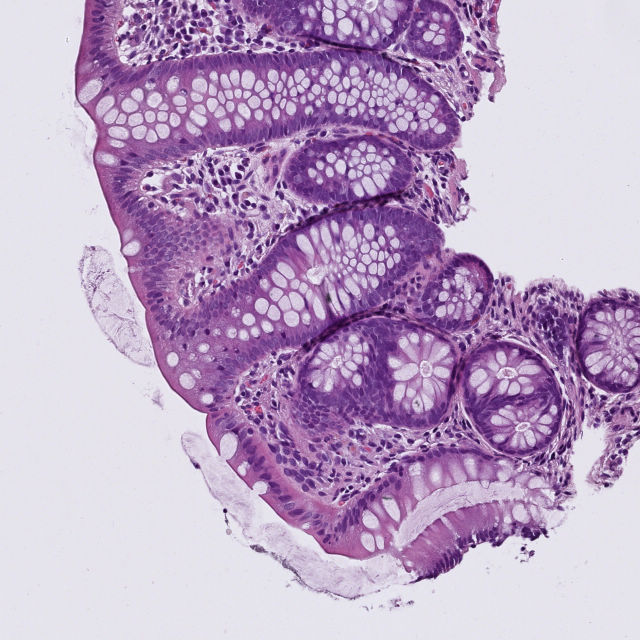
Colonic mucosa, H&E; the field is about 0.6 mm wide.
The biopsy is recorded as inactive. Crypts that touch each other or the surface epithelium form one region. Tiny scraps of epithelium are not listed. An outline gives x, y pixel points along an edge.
Epithelium:
85,0 75,98 95,126 93,163 159,369 205,415 216,449 234,441 227,462 236,475 263,486 275,513 328,554 392,555 417,581 450,571 481,544 546,536 542,512 564,488 513,459 546,450 566,406 555,374 514,342 461,357 449,336 485,314 495,288 487,264 457,253 430,276 410,317 369,319 444,239 423,216 383,204 414,175 400,148 369,133 302,147 284,171 291,191 339,206 298,224 249,276 195,305 181,303 182,274 229,255 243,232 192,202 165,208 142,190 150,170 206,149 325,127 373,129 425,151 450,145 461,127 446,97 386,51 405,33 419,58 453,59 464,42 454,12 438,0 241,0 254,20 323,49 135,65 118,47 123,0; excluding 524,492 522,497 501,501 485,500 452,510 439,517 412,541 401,547 396,544 396,534 409,514 436,492 459,484 477,484 481,489 487,489 497,483 520,487; excluding 234,395 240,377 258,362 281,350 302,348 308,355 298,369 288,408 302,436 313,439 354,421 424,430 440,423 461,390 475,426 499,453 476,446 441,445 405,457 351,503 328,505 302,493 283,476 235,407
601,297 579,316 574,337 577,366 597,387 623,394 639,387 639,304
Epithelium makes up about 65% of the tissue, in 2 regions, 2 cut by the border.